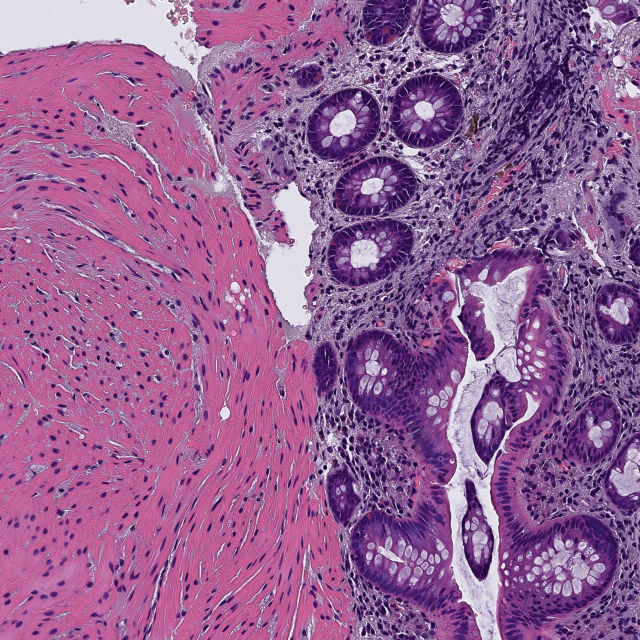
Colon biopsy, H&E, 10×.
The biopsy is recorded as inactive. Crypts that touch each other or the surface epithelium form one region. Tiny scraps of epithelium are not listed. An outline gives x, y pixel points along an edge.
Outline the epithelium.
320,67 310,65 296,71 293,76 297,80 298,85 302,88 312,87 317,85 323,78 323,72
369,92 361,88 343,89 315,109 308,119 307,140 316,155 338,161 356,154 375,139 381,126 381,111; excluding 350,111 354,117 353,128 347,133 335,135 332,132 332,122 340,113 345,111
366,1 362,11 364,36 370,43 382,47 404,34 412,20 415,0
438,74 408,80 392,99 391,126 399,140 416,149 431,149 446,142 464,117 458,90
419,9 419,36 430,50 445,56 469,50 484,40 496,18 492,0 423,0
586,0 603,19 618,27 630,24 637,15 631,0
409,226 396,219 377,219 342,230 333,237 327,251 332,276 353,288 391,276 412,254 415,236
418,179 407,164 392,156 372,157 342,175 333,199 339,210 354,217 392,213 413,200
528,246 494,250 430,280 425,297 440,325 430,346 413,349 373,329 360,333 346,352 353,401 394,426 422,469 415,509 404,517 382,511 363,517 349,537 352,560 369,583 428,614 444,639 482,639 453,572 448,494 459,468 449,428 469,354 480,362 496,347 476,285 494,286 517,271 525,280 513,346 518,377 497,371 470,420 479,457 493,463 489,492 497,529 470,486 459,524 463,552 477,577 486,577 497,560 501,639 543,639 558,620 595,603 620,567 618,542 602,521 575,514 536,523 520,500 524,462 557,414 572,369 551,307 555,277 542,254
540,236 540,240 549,247 560,251 570,251 576,245 581,234 572,223 564,220 554,223
328,343 320,346 314,356 313,368 319,392 329,390 334,384 338,371 336,357
611,283 597,295 593,312 606,341 617,346 629,344 639,337 639,294 624,285
338,466 331,470 326,481 326,499 335,523 344,527 354,514 360,496 351,473
606,397 589,401 565,434 566,453 579,464 593,466 605,460 619,440 623,419 614,402
639,432 625,442 603,478 608,499 625,512 639,509
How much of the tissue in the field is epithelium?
About 25%.